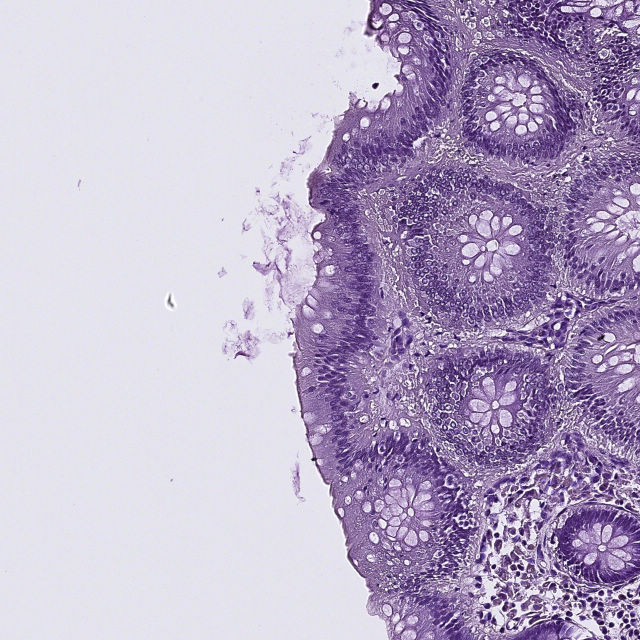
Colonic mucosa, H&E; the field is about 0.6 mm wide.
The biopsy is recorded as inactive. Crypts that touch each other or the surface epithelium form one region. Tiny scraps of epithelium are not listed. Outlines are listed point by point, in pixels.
Epithelium:
368,0 367,33 399,60 402,87 375,108 346,112 308,184 324,217 312,233 320,247 315,280 294,328 312,460 389,639 595,639 561,619 504,638 476,628 464,600 446,589 476,539 471,484 437,445 500,474 546,444 567,415 639,458 632,348 639,345 639,242 618,227 639,210 639,0 503,0 492,11 502,41 551,45 590,71 592,114 611,137 552,201 489,175 440,170 403,191 391,217 410,279 455,329 516,319 564,276 587,294 622,302 580,324 561,373 530,350 448,352 433,384 437,400 420,417 384,408 366,376 387,311 361,194 418,162 448,117 476,153 527,165 560,156 585,127 586,107 518,51 485,53 460,70 456,24 443,0
558,532 557,552 578,578 617,585 639,576 639,520 610,507 585,507
Epithelium makes up about 70% of the tissue, in 2 regions, 2 cut by the border.